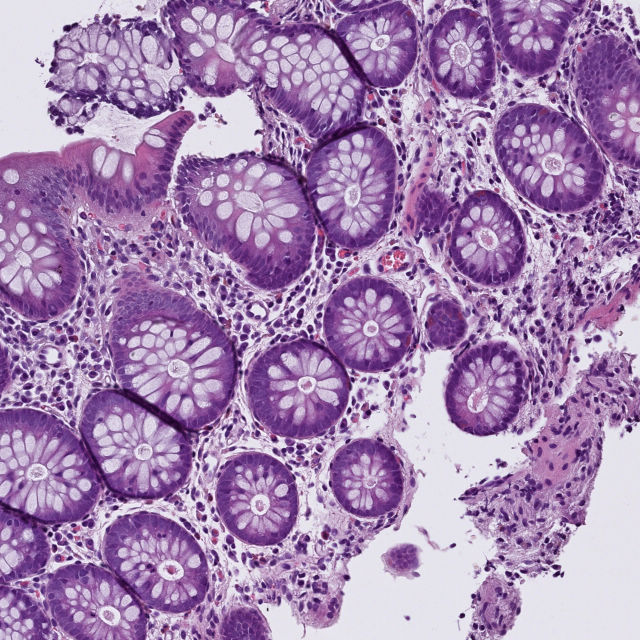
Colon biopsy, H&E, 10×.
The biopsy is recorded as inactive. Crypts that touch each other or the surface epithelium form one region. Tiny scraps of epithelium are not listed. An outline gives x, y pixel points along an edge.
Epithelium makes up about 55% of the tissue, in 17 regions, 7 cut by the border.
Epithelium:
405,0 331,0 348,14 334,29 281,24 256,7 265,0 170,0 159,22 70,31 54,44 45,84 60,96 47,107 56,127 83,135 102,106 138,119 165,116 133,152 90,138 0,159 0,298 36,320 70,307 81,277 73,215 88,209 133,222 163,204 195,122 179,107 189,90 260,94 311,140 304,173 275,153 190,156 174,200 201,244 266,291 307,270 317,226 346,249 374,245 393,215 398,160 364,113 368,89 400,84 416,61 418,24
455,9 433,29 428,45 429,63 436,81 446,91 466,101 476,100 487,94 496,76 492,38 479,14
486,0 505,58 514,69 531,76 556,65 567,31 587,1
508,110 494,128 494,150 519,194 552,213 577,211 599,196 604,164 576,122 536,104
602,36 580,54 575,95 609,156 639,170 639,65 627,44
425,187 409,202 406,221 415,234 430,239 445,224 451,210 447,197 442,192
477,191 456,215 448,252 460,272 473,281 504,286 520,275 528,242 514,210 496,193
0,342 0,396 11,382 11,367 7,351
131,264 115,283 109,326 122,387 91,399 77,435 38,410 0,410 0,639 48,639 45,614 14,587 47,564 46,527 81,519 103,489 134,501 177,491 192,469 194,434 234,397 230,337
401,291 378,277 355,278 332,295 325,309 327,345 302,338 266,351 247,381 248,405 256,419 272,433 298,440 330,428 350,396 347,369 382,372 408,350 414,318
443,297 430,308 427,314 426,329 430,340 434,344 446,348 455,345 464,336 467,323 459,306 452,300
504,342 488,342 468,352 448,378 445,406 451,422 468,434 483,438 506,431 526,401 523,361
202,547 167,517 128,514 106,533 107,566 61,568 47,587 48,604 74,639 146,639 148,607 176,615 204,600 210,569
244,452 232,458 220,476 217,509 237,538 269,547 284,540 297,523 299,490 282,463 267,454
362,438 346,445 335,456 330,466 330,485 342,508 353,515 372,519 397,507 404,493 405,479 399,460 389,448 378,441
219,628 219,639 269,639 266,622 254,609 232,610 223,618
411,543 393,549 388,554 387,564 389,567 397,572 404,573 413,570 418,566 419,556 417,548